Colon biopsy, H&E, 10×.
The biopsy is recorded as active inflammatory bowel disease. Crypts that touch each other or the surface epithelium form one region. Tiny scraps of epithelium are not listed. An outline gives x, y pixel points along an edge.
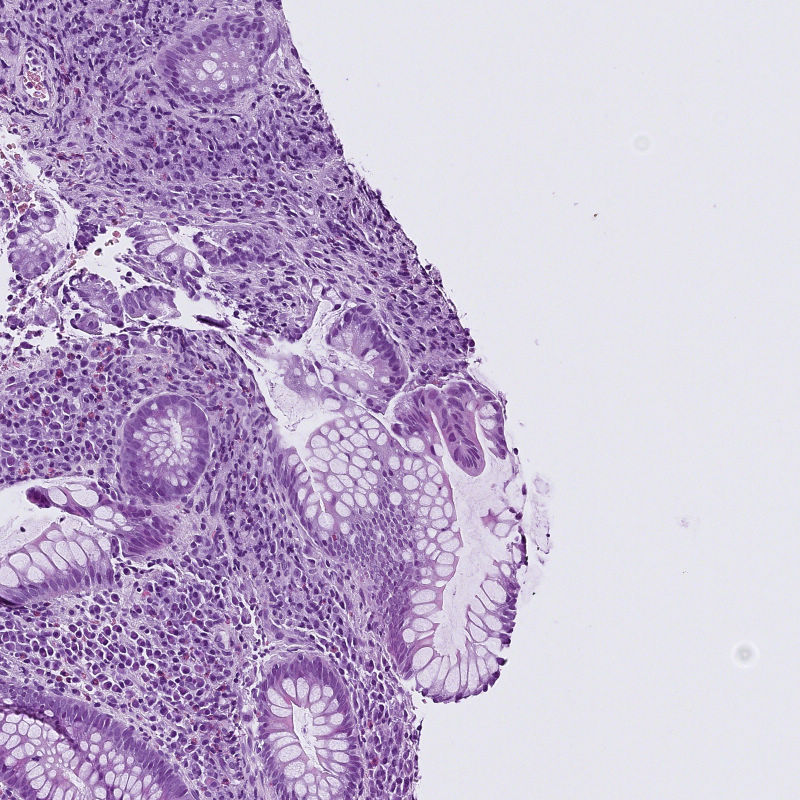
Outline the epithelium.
280,29 263,17 224,12 179,36 160,55 156,69 164,86 185,104 200,110 223,108 265,83 269,60 284,42
43,194 36,197 40,207 24,213 8,237 8,262 17,276 27,281 46,274 58,259 57,247 42,235 55,228 59,213
269,244 260,232 239,226 222,232 216,245 199,231 192,237 197,247 192,251 174,241 165,226 145,219 127,230 133,247 120,262 146,284 120,295 110,280 81,268 70,277 67,289 87,305 69,323 97,337 102,334 102,323 121,329 126,320 151,316 167,324 181,316 174,301 177,288 187,292 190,299 200,299 199,279 206,272 205,263 216,269 247,270 268,261
91,212 88,214 82,213 77,216 77,232 74,239 74,247 77,252 87,251 88,247 96,241 99,234 105,234 107,232 107,226
360,304 333,324 325,342 357,359 368,373 338,370 294,354 282,375 285,386 300,396 338,405 332,411 336,417 319,427 306,445 310,457 325,467 307,467 296,448 283,444 273,424 263,435 267,459 309,536 356,575 369,603 383,617 387,649 406,681 413,679 414,689 435,703 457,702 487,691 500,677 506,659 486,642 498,641 500,651 509,647 521,590 517,572 529,563 520,527 520,536 505,547 509,557 495,562 498,572 480,587 476,599 482,611 467,605 465,652 458,651 453,663 449,654 437,650 438,626 432,617 441,610 447,582 460,560 456,553 464,546 461,531 453,529 456,517 447,512 455,503 438,448 444,446 467,474 479,474 486,461 476,427 492,444 489,451 501,456 507,449 504,414 487,388 458,382 444,391 410,394 396,406 387,426 379,417 403,387 408,371 371,308
194,403 162,395 141,406 126,425 120,470 127,502 95,483 87,486 96,496 91,505 77,501 65,487 58,490 62,503 46,488 27,492 31,502 62,514 34,539 0,557 0,607 16,609 108,588 117,577 113,562 120,556 142,562 174,540 179,516 154,508 190,503 206,468 210,426
0,677 0,780 21,797 193,799 177,770 133,728 84,702
263,667 254,696 257,751 273,799 354,799 364,770 350,695 337,673 312,653; excluding 294,706 308,709 312,715 312,724 314,726 327,727 329,729 326,733 317,734 315,737 317,740 323,742 321,747 315,749 316,757 320,765 319,768 309,765 309,758 294,730
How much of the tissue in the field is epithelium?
About 35%.